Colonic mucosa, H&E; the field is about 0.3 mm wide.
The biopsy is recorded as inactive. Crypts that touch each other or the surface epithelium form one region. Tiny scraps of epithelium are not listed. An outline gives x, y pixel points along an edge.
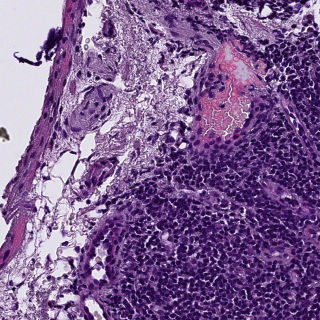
There is no epithelium in this field.